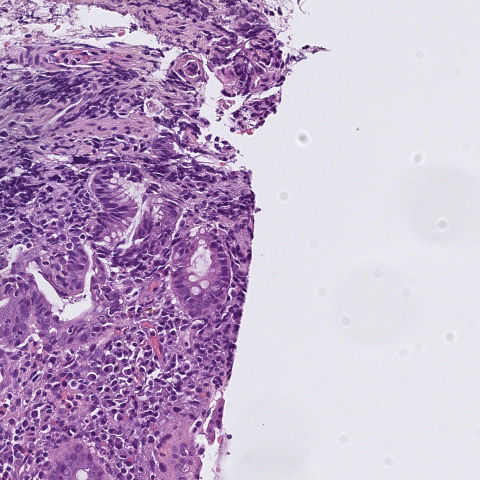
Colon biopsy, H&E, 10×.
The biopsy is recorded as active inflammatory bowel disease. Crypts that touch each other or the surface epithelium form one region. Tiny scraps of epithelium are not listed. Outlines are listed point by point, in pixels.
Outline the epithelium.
175,135 157,140 140,168 111,164 97,174 92,189 100,208 89,237 94,251 91,258 82,248 35,258 60,298 79,296 87,284 89,312 62,321 25,263 15,262 9,271 0,273 1,345 15,346 36,328 57,346 81,346 113,328 121,304 117,289 106,279 105,263 129,267 154,256 168,241 182,211 175,196 156,182 176,179
194,225 185,229 176,241 171,285 183,308 198,318 219,306 232,274 226,249 214,230
47,479 109,479 94,454 81,444 68,447 55,458
183,433 173,439 169,445 168,479 199,479 203,465 202,451 192,435
221,398 217,401 217,404 214,409 210,422 207,425 205,430 205,437 209,443 214,442 215,429 216,428 220,429 222,427 221,413 224,405 224,400
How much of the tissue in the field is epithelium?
About 20%.